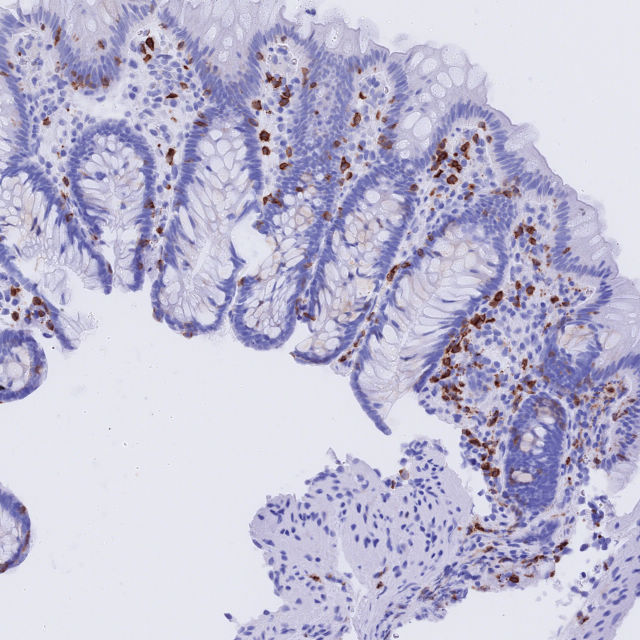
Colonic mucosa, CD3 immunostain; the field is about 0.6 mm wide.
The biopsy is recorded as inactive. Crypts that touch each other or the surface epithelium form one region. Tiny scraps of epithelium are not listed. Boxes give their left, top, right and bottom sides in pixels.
Epithelium makes up about 55% of the tissue, in 4 regions, 3 cut by the border.
Epithelium:
left=0, top=0, right=639, bottom=489
left=0, top=324, right=47, bottom=403
left=0, top=486, right=31, bottom=574
left=504, top=392, right=567, bottom=511